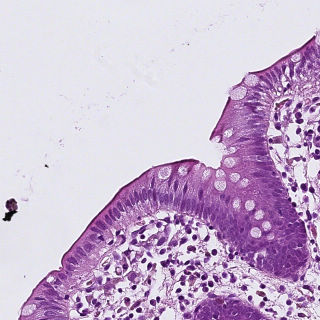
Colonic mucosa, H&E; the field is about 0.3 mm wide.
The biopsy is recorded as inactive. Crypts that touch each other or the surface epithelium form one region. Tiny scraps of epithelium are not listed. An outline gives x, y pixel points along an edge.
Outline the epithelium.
319,35 236,87 242,94 229,100 212,133 225,147 217,167 185,159 124,186 33,290 19,319 72,319 74,285 131,226 157,212 203,221 260,272 294,280 309,259 308,235 270,154 269,127 280,95 319,72
194,319 272,319 247,303 230,297 214,297 205,301
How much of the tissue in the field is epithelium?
About 50%.